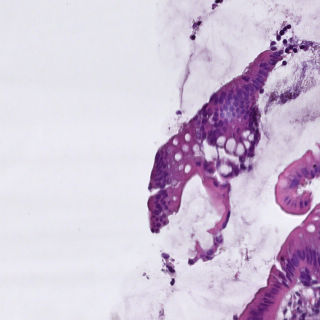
Colonic mucosa, H&E; the field is about 0.3 mm wide.
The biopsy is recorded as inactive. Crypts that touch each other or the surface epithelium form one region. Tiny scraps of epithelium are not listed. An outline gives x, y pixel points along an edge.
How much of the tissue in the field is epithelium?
About 40%.
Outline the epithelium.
(275, 46) (261, 53) (241, 75) (214, 93) (158, 150) (154, 159) (148, 201) (151, 230) (156, 232) (165, 227) (179, 211) (184, 190) (195, 176) (219, 218) (208, 230) (213, 236) (212, 246) (203, 250) (197, 241) (197, 254) (189, 259) (190, 264) (198, 258) (210, 259) (223, 242) (220, 232) (226, 227) (232, 210) (233, 182) (247, 169) (262, 137) (259, 97) (283, 56)
(319, 143) (314, 150) (307, 151) (290, 164) (278, 178) (275, 199) (280, 207) (289, 214) (304, 215) (305, 218) (286, 239) (271, 267) (266, 284) (255, 294) (239, 319) (278, 319) (283, 301) (298, 283) (297, 273) (301, 268) (308, 269) (319, 283) (319, 203) (313, 203) (314, 197) (306, 188) (319, 178)